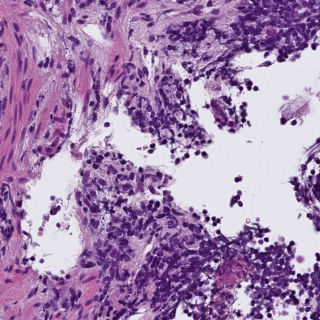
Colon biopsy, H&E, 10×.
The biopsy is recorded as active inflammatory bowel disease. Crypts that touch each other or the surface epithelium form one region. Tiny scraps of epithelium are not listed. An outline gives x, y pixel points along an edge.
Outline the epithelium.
There is no epithelium in this field.